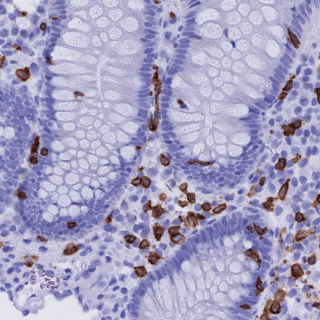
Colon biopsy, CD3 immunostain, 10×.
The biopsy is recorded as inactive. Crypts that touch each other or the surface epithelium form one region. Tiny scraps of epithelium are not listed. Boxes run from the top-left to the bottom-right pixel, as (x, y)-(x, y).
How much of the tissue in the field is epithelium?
About 60%.
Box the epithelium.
(0, 0)-(161, 244)
(157, 0)-(319, 193)
(127, 211)-(275, 319)